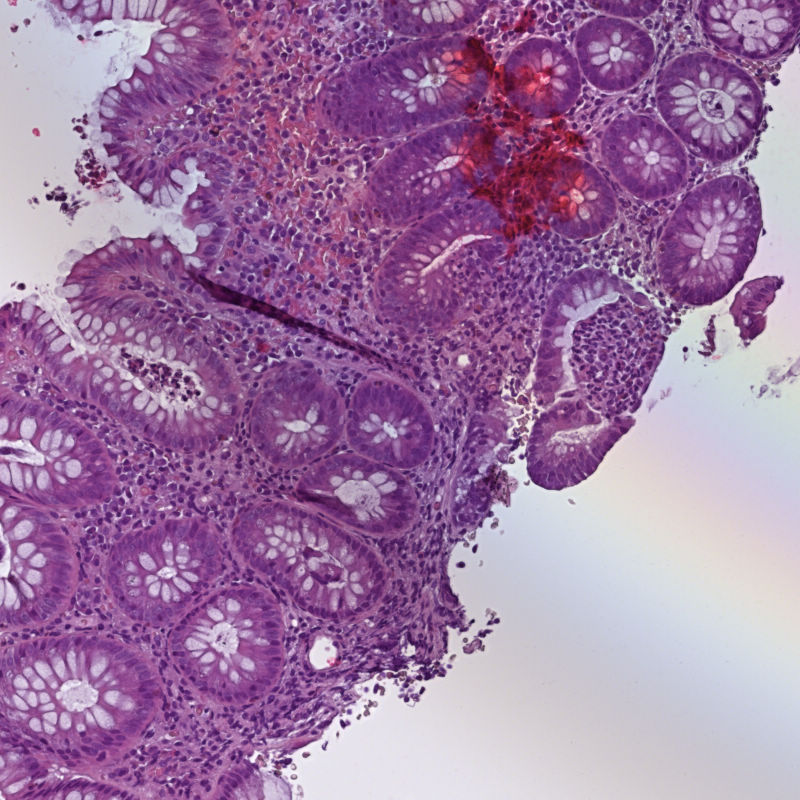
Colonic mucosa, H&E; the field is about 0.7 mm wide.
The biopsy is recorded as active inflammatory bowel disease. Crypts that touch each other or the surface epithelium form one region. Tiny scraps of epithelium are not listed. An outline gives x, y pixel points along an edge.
Epithelium:
(213, 0) (52, 0) (81, 24) (160, 24) (141, 62) (98, 101) (101, 144) (118, 179) (154, 208) (183, 194) (179, 175) (201, 179) (182, 208) (193, 250) (163, 234) (121, 235) (69, 265) (58, 295) (74, 334) (29, 299) (0, 310) (0, 564) (8, 558) (10, 566) (0, 575) (0, 631) (39, 625) (66, 609) (76, 558) (50, 511) (100, 501) (115, 483) (109, 454) (89, 430) (6, 384) (14, 344) (72, 396) (170, 450) (213, 451) (240, 419) (240, 388) (225, 361) (129, 285) (133, 274) (186, 288) (205, 283) (227, 233) (236, 165) (207, 145) (169, 158) (146, 146) (150, 123) (206, 96) (235, 58) (238, 36)
(384, 0) (390, 28) (428, 38) (342, 70) (323, 85) (316, 113) (332, 131) (355, 139) (433, 126) (373, 171) (354, 209) (372, 226) (420, 220) (385, 258) (373, 305) (394, 327) (442, 331) (461, 319) (513, 237) (500, 203) (457, 202) (499, 177) (510, 154) (505, 140) (487, 124) (439, 125) (473, 109) (488, 92) (493, 70) (480, 43) (450, 34) (472, 27) (490, 0)
(663, 0) (585, 0) (613, 17) (597, 18) (578, 32) (576, 56) (558, 42) (543, 38) (529, 39) (516, 47) (501, 68) (505, 97) (524, 117) (543, 121) (563, 115) (574, 105) (582, 87) (582, 71) (594, 86) (609, 92) (639, 83) (651, 69) (655, 48) (644, 30) (624, 19) (647, 17)
(746, 71) (706, 51) (675, 60) (656, 90) (659, 111) (669, 126) (632, 115) (615, 120) (604, 133) (601, 154) (619, 183) (648, 201) (676, 193) (688, 171) (683, 143) (714, 163) (740, 156) (766, 113) (763, 96)
(704, 34) (726, 52) (747, 60) (780, 56) (799, 33) (799, 0) (701, 0)
(562, 155) (552, 160) (539, 176) (536, 187) (539, 210) (544, 221) (560, 234) (572, 239) (596, 236) (615, 219) (616, 196) (591, 164) (573, 155)
(727, 175) (699, 187) (675, 211) (659, 243) (658, 268) (672, 298) (699, 307) (743, 281) (730, 313) (742, 338) (752, 341) (765, 329) (782, 282) (775, 275) (743, 281) (757, 251) (763, 209) (744, 179)
(286, 366) (253, 406) (249, 428) (259, 452) (278, 466) (297, 468) (329, 451) (346, 425) (349, 442) (364, 457) (340, 455) (301, 478) (298, 495) (370, 534) (406, 529) (418, 502) (395, 469) (413, 468) (430, 456) (435, 430) (425, 404) (403, 386) (376, 378) (358, 389) (346, 412) (309, 362)
(647, 296) (603, 269) (586, 268) (562, 281) (550, 297) (542, 324) (535, 367) (534, 388) (537, 392) (552, 400) (564, 386) (564, 355) (575, 313) (590, 304) (619, 295) (649, 308) (652, 302)
(241, 512) (232, 529) (235, 549) (303, 611) (349, 622) (383, 598) (388, 575) (359, 538) (286, 502) (261, 502)
(498, 391) (478, 395) (468, 414) (450, 494) (451, 527) (458, 538) (481, 521) (505, 479) (498, 461) (506, 452) (507, 405)
(632, 417) (609, 414) (607, 423) (598, 429) (601, 418) (580, 400) (556, 404) (539, 417) (528, 439) (526, 459) (531, 479) (550, 491) (581, 483) (630, 430)
(0, 650) (3, 799) (144, 799) (87, 776) (117, 766) (156, 716) (163, 688) (147, 657) (82, 634)
(126, 535) (105, 565) (115, 605) (154, 627) (180, 619) (169, 638) (172, 656) (203, 697) (240, 705) (263, 696) (285, 662) (285, 621) (276, 598) (248, 586) (220, 589) (197, 604) (221, 562) (217, 536) (200, 521) (170, 520)
(268, 777) (255, 762) (245, 762) (228, 771) (208, 799) (265, 799)
Epithelium makes up about 45% of the tissue, in 15 regions, 6 cut by the border.